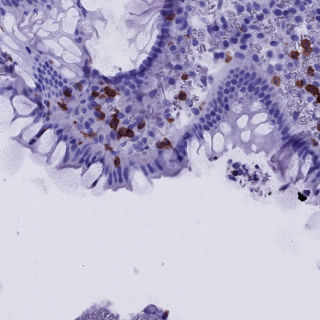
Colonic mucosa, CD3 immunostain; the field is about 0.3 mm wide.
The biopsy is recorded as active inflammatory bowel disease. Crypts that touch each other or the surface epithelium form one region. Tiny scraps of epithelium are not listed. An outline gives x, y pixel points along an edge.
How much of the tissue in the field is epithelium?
About 55%.
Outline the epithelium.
0,0 0,107 9,108 9,125 21,124 11,141 52,173 74,174 97,194 134,191 139,178 152,186 192,171 196,157 216,163 240,151 262,157 281,184 298,188 304,201 319,207 319,146 292,119 277,83 250,61 222,68 192,119 148,151 108,154 61,110 93,82 122,87 138,102 147,96 172,42 181,0 131,0 125,6 136,56 130,68 113,73 95,64 93,46 108,24 101,9 83,0